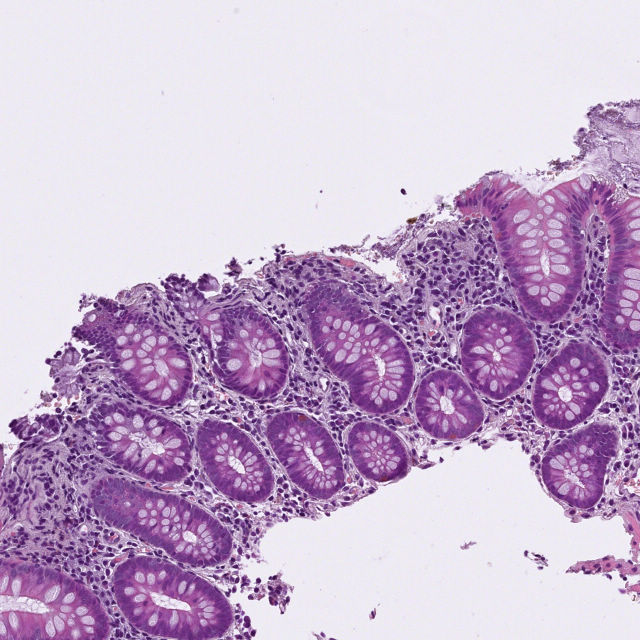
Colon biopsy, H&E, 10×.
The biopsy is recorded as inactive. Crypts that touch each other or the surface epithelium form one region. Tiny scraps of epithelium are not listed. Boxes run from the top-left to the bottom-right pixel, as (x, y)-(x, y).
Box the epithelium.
(454, 173)-(639, 349)
(74, 298)-(194, 408)
(164, 274)-(290, 400)
(303, 281)-(415, 415)
(415, 309)-(536, 441)
(532, 342)-(609, 430)
(8, 413)-(63, 443)
(88, 401)-(192, 484)
(89, 477)-(233, 568)
(197, 419)-(275, 504)
(266, 412)-(346, 500)
(347, 422)-(410, 483)
(541, 423)-(619, 510)
(0, 558)-(110, 639)
(113, 557)-(233, 639)
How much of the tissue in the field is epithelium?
About 50%.